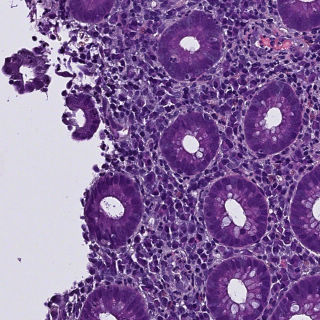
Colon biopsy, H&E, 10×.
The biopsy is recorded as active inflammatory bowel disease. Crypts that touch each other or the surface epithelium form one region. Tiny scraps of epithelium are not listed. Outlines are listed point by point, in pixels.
Epithelium:
39,49 20,51 6,61 4,71 17,90 22,93 40,90 49,83 49,63
74,94 65,100 67,110 64,121 76,139 88,140 98,129 99,114 94,101 89,96
69,10 81,22 94,23 110,12 116,0 70,0
203,12 194,12 175,23 159,42 160,61 175,78 198,76 209,70 221,56 220,28
201,113 180,116 164,133 160,143 171,167 185,175 204,170 220,145 217,126
281,81 268,84 254,98 244,122 246,142 263,155 288,147 302,129 302,106 291,88
277,0 278,11 288,27 301,32 319,27 319,0
122,174 98,180 87,194 84,208 89,232 95,240 114,248 129,239 142,217 138,189
229,176 210,189 204,217 216,239 230,247 243,247 257,242 265,233 268,208 258,187 240,176
318,166 298,184 292,201 290,219 299,239 308,248 319,253 319,219 315,217 313,211 314,205 319,199
79,319 102,319 103,315 115,319 150,318 137,292 131,288 104,286 88,297
262,262 251,257 236,257 223,262 212,272 206,286 206,299 215,319 257,319 261,315 271,286 270,274
319,277 309,277 296,284 282,297 271,319 291,319 300,315 319,319
Epithelium makes up about 35% of the tissue, in 13 regions, 6 cut by the border.